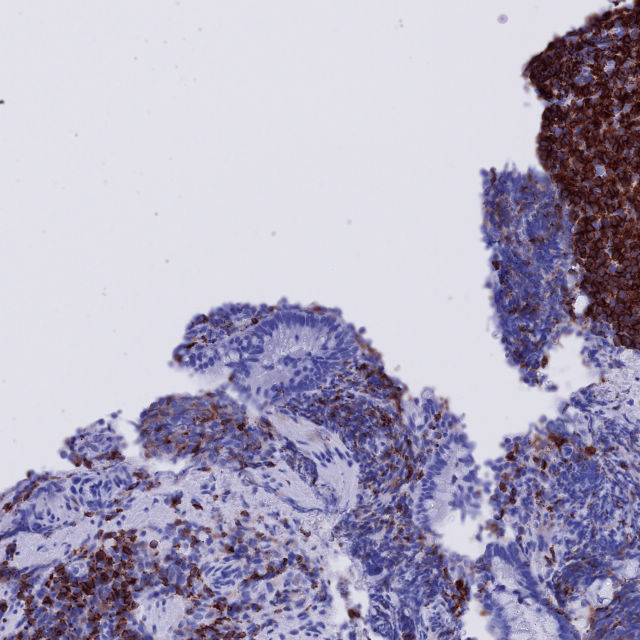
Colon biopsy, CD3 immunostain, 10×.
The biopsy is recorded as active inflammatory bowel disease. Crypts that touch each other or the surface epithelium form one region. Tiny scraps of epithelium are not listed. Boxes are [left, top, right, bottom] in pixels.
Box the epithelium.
[178, 311, 359, 406]
[416, 433, 472, 537]
[472, 543, 575, 639]
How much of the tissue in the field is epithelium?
About 10%.